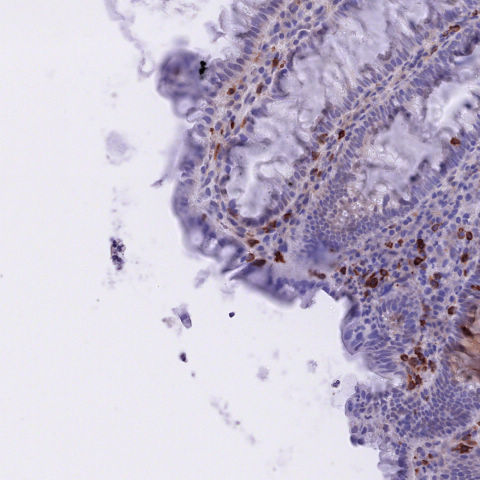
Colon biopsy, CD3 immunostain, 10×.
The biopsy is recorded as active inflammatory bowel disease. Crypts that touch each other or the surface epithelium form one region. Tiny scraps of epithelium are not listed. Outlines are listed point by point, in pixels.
Epithelium:
234,0 229,15 219,19 229,42 218,57 181,50 159,68 160,92 174,114 192,125 171,151 163,176 176,181 171,206 185,246 218,263 231,281 285,306 300,301 310,307 320,291 345,301 344,349 380,380 356,383 345,404 352,440 379,451 384,479 412,479 412,444 450,436 479,412 479,259 458,294 438,373 412,393 400,360 421,330 419,298 399,291 363,316 330,272 348,248 410,212 479,141 479,21 371,107 294,234 287,260 275,264 218,228 195,198 220,100 251,68 267,28 289,0; excluding 467,87 469,95 461,100 452,109 452,119 459,126 459,131 457,133 455,133 448,126 438,129 426,119 428,112 442,111 443,107 460,88 464,86
479,0 344,0 289,51 229,147 219,186 231,216 260,227 279,215 344,115; excluding 277,144 278,150 271,159 273,162 281,165 288,164 293,168 291,175 288,178 278,173 271,178 267,178 258,173 256,175 257,184 252,189 252,197 247,202 238,204 234,199 229,199 228,195 230,193 236,194 241,190 241,182 246,177 248,162 246,154 259,155 269,150 274,144; excluding 256,122 258,119 273,118 276,122 284,125 285,130 283,132 277,130 275,131 275,139 273,141 270,138 263,138 255,131
479,457 468,447 458,446 448,456 445,466 436,479 479,479
Epithelium makes up about 65% of the tissue, in 3 regions, 3 cut by the border.